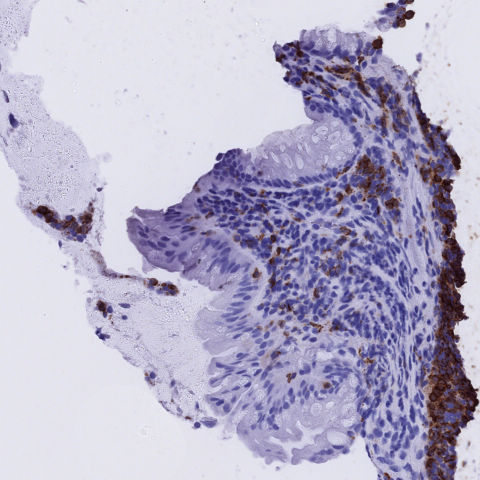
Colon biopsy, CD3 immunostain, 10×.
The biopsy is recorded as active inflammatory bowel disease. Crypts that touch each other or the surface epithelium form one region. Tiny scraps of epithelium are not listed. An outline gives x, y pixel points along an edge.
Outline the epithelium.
313,98 303,105 306,124 280,129 252,150 220,154 178,203 139,208 126,223 147,268 213,294 194,321 209,356 203,399 259,457 293,466 348,454 375,409 359,357 337,334 277,336 257,314 262,271 210,228 202,211 208,194 224,187 294,190 336,180 355,166 365,145 356,119
297,39 298,46 307,54 324,61 339,61 350,66 363,64 379,57 383,52 382,40 371,37 363,31 343,31 339,28 305,29
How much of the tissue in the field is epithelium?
About 30%.